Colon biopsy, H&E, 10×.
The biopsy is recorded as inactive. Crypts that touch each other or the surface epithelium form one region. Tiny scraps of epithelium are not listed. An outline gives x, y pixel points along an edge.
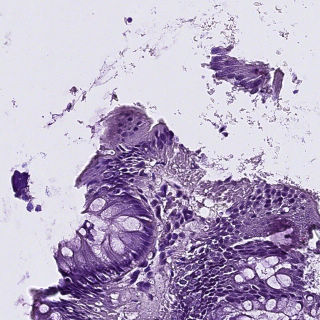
Epithelium makes up about 60% of the tissue, in 3 regions, 2 cut by the border.
Epithelium:
(141, 109) (124, 106) (113, 113) (99, 152) (78, 176) (76, 186) (87, 188) (88, 214) (106, 224) (103, 236) (98, 237) (93, 224) (85, 224) (59, 246) (55, 260) (61, 278) (35, 295) (32, 319) (107, 319) (116, 284) (154, 248) (156, 223) (134, 189) (147, 162) (173, 156) (178, 141)
(212, 52) (212, 58) (207, 66) (213, 71) (212, 76) (215, 80) (229, 82) (240, 91) (248, 93) (255, 106) (259, 100) (265, 104) (269, 99) (277, 110) (283, 108) (280, 104) (282, 99) (280, 92) (285, 73) (279, 66) (272, 67) (268, 62) (261, 60) (248, 61) (230, 54) (232, 47) (229, 45) (217, 47)
(318, 197) (260, 181) (218, 222) (199, 255) (176, 269) (167, 319) (319, 319) (319, 293) (305, 279) (308, 255) (319, 255)